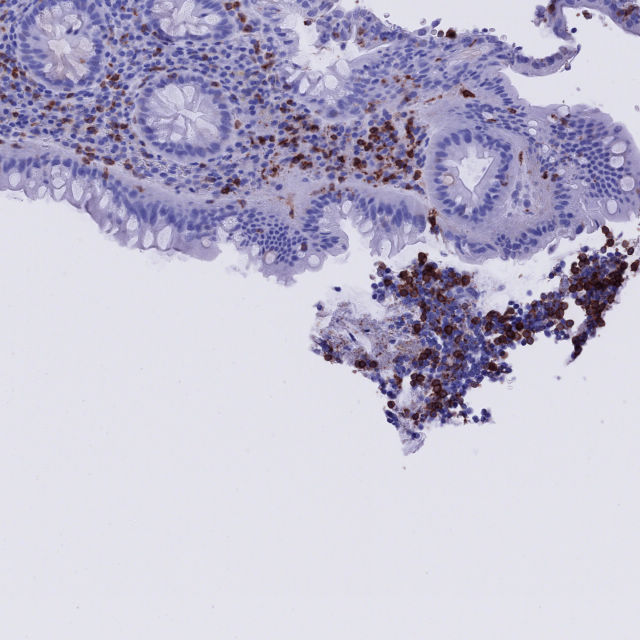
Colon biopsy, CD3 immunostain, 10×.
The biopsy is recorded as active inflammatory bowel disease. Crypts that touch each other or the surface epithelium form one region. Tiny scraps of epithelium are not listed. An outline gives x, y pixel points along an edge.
Epithelium:
(0, 148) (0, 191) (66, 202) (121, 244) (208, 260) (232, 245) (284, 284) (349, 251) (347, 220) (377, 256) (432, 236) (466, 263) (522, 262) (554, 240) (638, 217) (639, 151) (600, 109) (534, 105) (504, 71) (547, 76) (577, 55) (566, 8) (596, 11) (639, 37) (639, 0) (551, 0) (541, 19) (564, 43) (542, 57) (490, 33) (432, 36) (439, 17) (409, 31) (336, 0) (251, 0) (283, 47) (280, 85) (335, 120) (402, 107) (429, 122) (430, 207) (404, 193) (316, 184) (296, 201) (206, 205) (52, 148); excluding (521, 165) (524, 165) (533, 188) (533, 196) (535, 200) (535, 207) (533, 211) (528, 214) (513, 213) (508, 208) (512, 188); excluding (484, 161) (486, 164) (481, 169) (480, 175) (476, 178) (474, 184) (469, 187) (461, 175) (460, 168) (471, 159); excluding (295, 19) (300, 17) (303, 25) (315, 32) (316, 38) (312, 45) (318, 54) (330, 51) (334, 44) (341, 49) (345, 49) (349, 42) (357, 47) (359, 54) (356, 56) (353, 53) (343, 55) (330, 64) (325, 70) (315, 70) (308, 62) (301, 63) (298, 59) (301, 50) (300, 35) (295, 29)
(42, 0) (20, 24) (21, 59) (51, 87) (72, 90) (90, 84) (102, 68) (104, 45) (109, 41) (102, 13) (92, 0)
(141, 93) (139, 129) (163, 155) (182, 162) (219, 153) (230, 139) (233, 115) (227, 98) (200, 75) (172, 73)
(146, 0) (148, 22) (165, 41) (222, 40) (234, 34) (227, 11) (216, 0)
Epithelium makes up about 50% of the tissue, in 4 regions, 3 cut by the border.